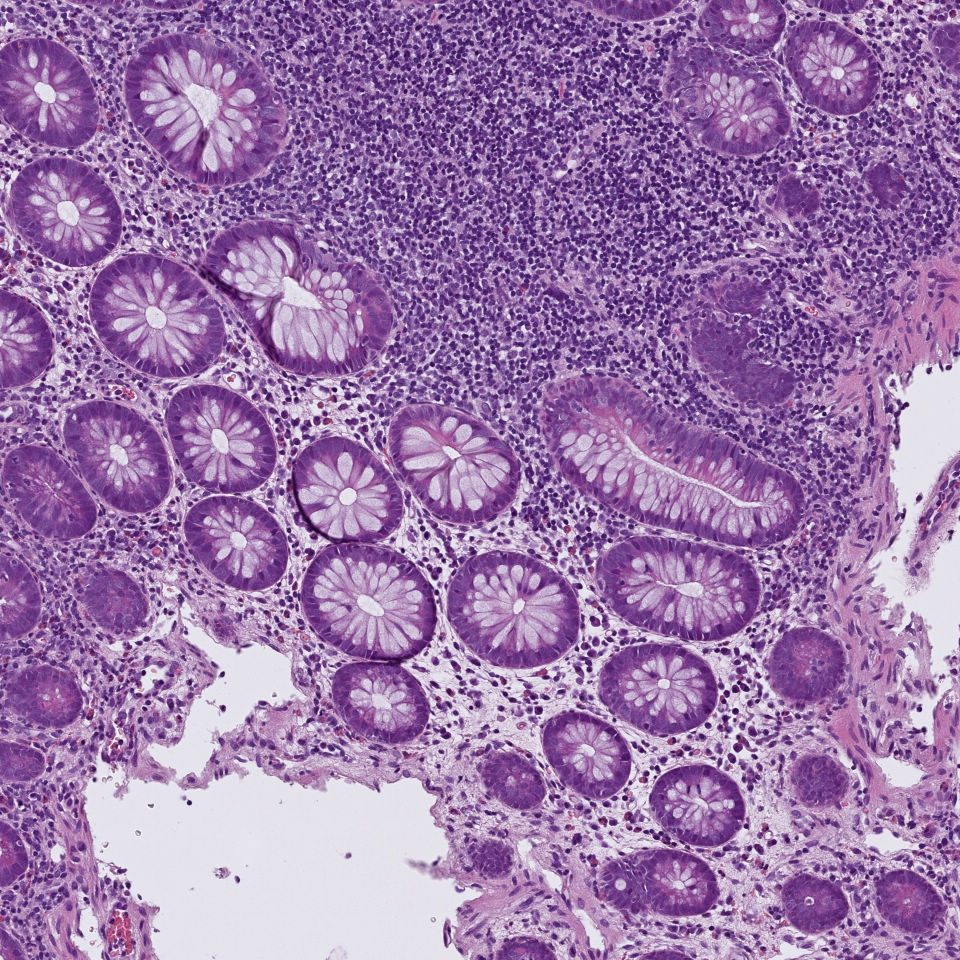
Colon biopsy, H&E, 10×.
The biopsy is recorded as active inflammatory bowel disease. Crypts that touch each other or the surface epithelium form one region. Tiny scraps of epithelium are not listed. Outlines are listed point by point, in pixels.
Epithelium:
(10, 43) (0, 52) (0, 110) (7, 122) (53, 147) (86, 143) (96, 132) (100, 112) (79, 61) (46, 39)
(149, 42) (125, 80) (130, 115) (145, 139) (202, 185) (225, 187) (258, 173) (284, 140) (285, 115) (257, 67) (190, 33); excluding (191, 84) (207, 89) (217, 97) (216, 111) (206, 126) (199, 111) (185, 93) (185, 88)
(142, 0) (147, 6) (158, 10) (178, 10) (200, 0)
(586, 0) (606, 15) (636, 22) (663, 16) (682, 0)
(674, 58) (666, 93) (707, 145) (731, 155) (753, 156) (772, 148) (787, 133) (791, 117) (777, 85) (750, 65) (705, 47)
(701, 17) (711, 42) (751, 56) (772, 50) (787, 21) (778, 0) (713, 0)
(801, 23) (785, 45) (786, 66) (799, 90) (831, 114) (860, 112) (872, 102) (880, 84) (875, 57) (861, 39) (837, 24)
(802, 0) (805, 3) (813, 7) (835, 15) (850, 15) (856, 13) (863, 9) (869, 0)
(949, 24) (939, 29) (932, 41) (932, 48) (940, 61) (959, 76) (959, 24)
(35, 162) (11, 188) (8, 217) (21, 236) (44, 256) (74, 268) (106, 258) (123, 228) (110, 187) (71, 159)
(99, 275) (90, 315) (106, 348) (121, 360) (170, 380) (198, 373) (218, 358) (226, 339) (221, 314) (204, 285) (164, 256) (136, 253)
(218, 237) (205, 259) (207, 276) (271, 361) (304, 376) (334, 378) (378, 358) (394, 316) (386, 294) (360, 267) (326, 255) (274, 221) (247, 223); excluding (284, 278) (288, 277) (295, 281) (301, 288) (313, 295) (321, 306) (317, 309) (285, 302)
(790, 177) (780, 185) (775, 197) (775, 207) (789, 217) (806, 218) (818, 209) (819, 193) (813, 185) (797, 177)
(867, 174) (867, 183) (873, 194) (887, 205) (899, 202) (906, 189) (901, 175) (886, 164) (880, 164)
(0, 290) (0, 389) (12, 389) (36, 379) (55, 346) (41, 313) (21, 296)
(545, 398) (544, 430) (562, 474) (645, 524) (765, 548) (803, 519) (806, 499) (792, 476) (678, 421) (624, 383) (573, 377)
(693, 334) (693, 354) (701, 367) (739, 401) (754, 407) (775, 405) (793, 392) (791, 373) (752, 361) (740, 336) (722, 322) (707, 320)
(767, 292) (763, 285) (756, 281) (744, 280) (733, 283) (726, 288) (721, 305) (730, 313) (749, 315) (756, 312) (763, 304)
(13, 451) (5, 461) (2, 480) (22, 517) (53, 539) (66, 541) (86, 534) (95, 524) (97, 508) (67, 465) (37, 445)
(71, 411) (65, 420) (65, 442) (90, 486) (115, 508) (133, 514) (161, 505) (169, 495) (173, 474) (153, 426) (136, 411) (111, 401) (92, 401)
(191, 385) (171, 400) (166, 412) (173, 451) (189, 479) (220, 494) (190, 511) (186, 538) (212, 576) (238, 590) (263, 590) (287, 567) (285, 533) (262, 507) (226, 495) (251, 491) (269, 478) (277, 460) (273, 432) (265, 417) (235, 392)
(326, 437) (295, 461) (289, 482) (295, 518) (328, 543) (305, 575) (303, 611) (323, 641) (362, 659) (334, 677) (340, 716) (370, 741) (405, 744) (430, 716) (425, 692) (403, 664) (433, 640) (434, 591) (409, 559) (374, 546) (405, 512) (391, 473) (359, 443)
(404, 410) (390, 429) (390, 452) (435, 516) (458, 524) (489, 522) (514, 501) (520, 465) (487, 426) (437, 404)
(0, 555) (0, 642) (19, 638) (36, 626) (42, 601) (34, 577) (26, 567)
(86, 575) (84, 606) (100, 627) (130, 638) (146, 626) (150, 607) (140, 586) (130, 576) (110, 567)
(216, 617) (213, 620) (213, 628) (216, 635) (224, 643) (231, 644) (235, 638) (234, 622) (227, 615)
(469, 560) (451, 582) (447, 617) (481, 659) (526, 670) (556, 661) (578, 640) (580, 607) (559, 574) (511, 551)
(597, 568) (616, 613) (639, 628) (688, 642) (716, 642) (740, 632) (754, 618) (761, 594) (746, 560) (676, 538) (630, 539)
(795, 628) (774, 646) (767, 671) (775, 692) (789, 701) (810, 705) (838, 689) (846, 673) (847, 658) (832, 636) (813, 627)
(0, 742) (0, 780) (28, 782) (42, 773) (45, 760) (41, 753) (24, 743)
(25, 669) (8, 687) (7, 704) (10, 709) (35, 724) (51, 729) (72, 724) (80, 715) (84, 702) (83, 692) (74, 677) (49, 666)
(498, 753) (485, 764) (481, 774) (485, 787) (510, 808) (529, 811) (538, 806) (546, 793) (540, 772) (516, 753)
(550, 720) (542, 746) (564, 783) (595, 800) (616, 794) (625, 785) (633, 758) (627, 741) (613, 726) (581, 712) (564, 712)
(605, 665) (599, 683) (602, 702) (626, 723) (656, 737) (700, 726) (718, 699) (708, 664) (676, 643) (630, 647)
(667, 772) (649, 797) (650, 810) (662, 827) (682, 841) (705, 848) (717, 847) (736, 835) (746, 805) (733, 779) (703, 763)
(802, 757) (789, 774) (796, 797) (811, 809) (822, 811) (836, 807) (847, 793) (850, 783) (843, 767) (824, 754)
(0, 821) (0, 887) (4, 887) (25, 871) (29, 857) (18, 832)
(485, 839) (468, 850) (462, 863) (467, 873) (493, 888) (500, 880) (509, 876) (514, 866) (515, 854) (508, 845) (494, 839)
(600, 874) (603, 900) (621, 912) (635, 915) (696, 916) (707, 911) (720, 893) (715, 873) (707, 863) (678, 850) (628, 854) (613, 859)
(787, 881) (781, 901) (788, 920) (801, 932) (821, 933) (847, 916) (849, 904) (834, 883) (812, 874) (797, 874)
(885, 874) (876, 883) (875, 904) (894, 928) (926, 937) (945, 921) (947, 910) (943, 900) (926, 880) (907, 870)
(0, 928) (0, 959) (26, 959) (18, 942) (5, 930)
(496, 955) (496, 959) (557, 959) (547, 944) (534, 937) (514, 938)
Epithelium makes up about 35% of the tissue, in 43 regions, 12 cut by the border.